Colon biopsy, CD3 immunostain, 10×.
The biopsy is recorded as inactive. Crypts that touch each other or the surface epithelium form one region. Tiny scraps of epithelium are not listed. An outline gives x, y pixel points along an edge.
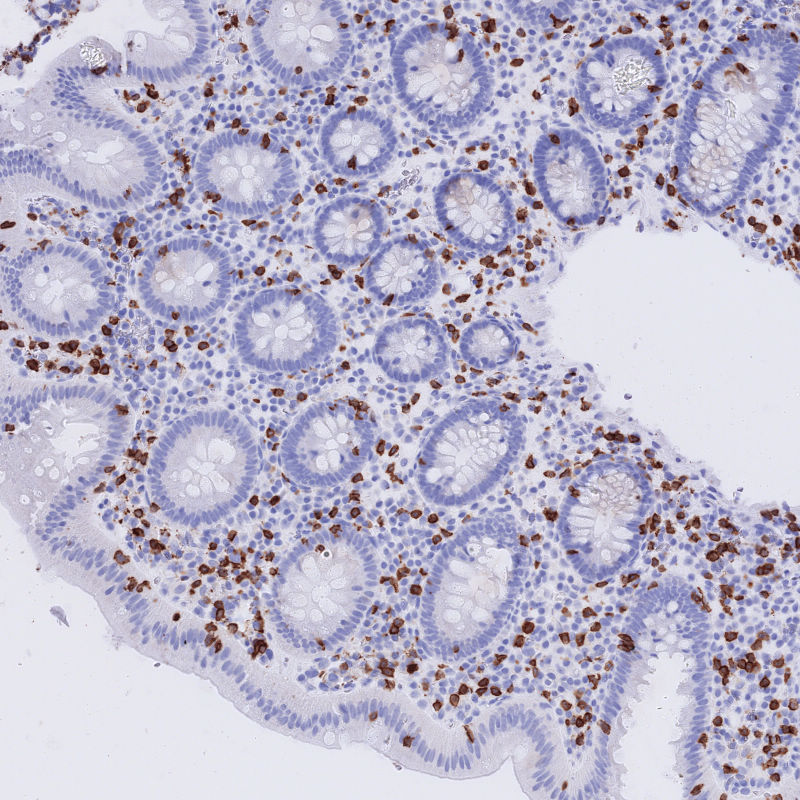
Epithelium makes up about 50% of the tissue, in 23 regions, 6 cut by the border.
Epithelium:
(209, 0) (143, 0) (152, 17) (172, 23) (161, 36) (131, 30) (122, 51) (87, 36) (53, 62) (6, 115) (0, 109) (0, 314) (11, 326) (52, 341) (84, 339) (114, 309) (115, 283) (103, 261) (84, 246) (31, 232) (19, 204) (29, 195) (56, 194) (119, 212) (155, 196) (166, 178) (166, 157) (109, 91) (143, 86) (153, 92) (198, 77) (217, 44); excluding (76, 280) (77, 282) (69, 287) (67, 286) (64, 289) (60, 297) (63, 304) (59, 310) (54, 310) (49, 304) (46, 304) (43, 301) (42, 296) (50, 287) (50, 283) (52, 281) (59, 280) (63, 282) (68, 278); excluding (123, 145) (122, 150) (111, 156) (109, 161) (105, 164) (89, 162) (85, 156) (81, 155) (82, 152) (94, 153) (102, 143) (118, 140)
(252, 1) (250, 45) (265, 75) (302, 88) (340, 76) (354, 50) (353, 29) (340, 0); excluding (286, 4) (291, 4) (294, 11) (298, 14) (301, 12) (303, 4) (314, 7) (316, 9) (316, 19) (313, 26) (325, 26) (333, 30) (334, 37) (331, 40) (320, 39) (318, 42) (323, 48) (325, 56) (323, 62) (318, 63) (313, 59) (314, 48) (309, 42) (306, 42) (302, 49) (299, 49) (295, 42) (282, 43) (281, 35) (284, 31) (284, 22) (287, 19) (283, 13)
(334, 114) (321, 134) (322, 155) (328, 164) (347, 177) (373, 177) (386, 171) (395, 160) (398, 132) (392, 121) (370, 108) (349, 107)
(414, 27) (391, 52) (399, 98) (428, 126) (471, 126) (487, 108) (495, 84) (487, 57) (472, 35) (447, 22)
(502, 0) (517, 21) (529, 28) (556, 29) (565, 24) (584, 1)
(650, 39) (606, 39) (579, 62) (576, 94) (583, 111) (598, 127) (607, 131) (627, 130) (658, 102) (668, 83) (668, 73) (660, 50)
(636, 0) (645, 8) (655, 13) (660, 13) (667, 11) (672, 8) (681, 7) (685, 0)
(789, 27) (740, 34) (694, 82) (669, 175) (680, 202) (705, 219) (733, 209) (784, 141) (799, 82) (799, 35)
(180, 237) (148, 253) (137, 275) (137, 289) (152, 313) (180, 324) (196, 323) (225, 306) (236, 271) (230, 254) (216, 244)
(202, 147) (195, 165) (195, 183) (217, 210) (238, 217) (260, 217) (287, 206) (301, 189) (289, 148) (266, 133) (230, 130)
(318, 216) (312, 231) (315, 246) (334, 264) (365, 264) (365, 283) (374, 298) (387, 305) (405, 305) (437, 294) (441, 270) (436, 255) (412, 236) (384, 243) (386, 219) (378, 204) (366, 198) (344, 197)
(464, 170) (436, 189) (435, 214) (460, 246) (479, 253) (496, 252) (515, 235) (513, 201) (494, 179)
(546, 132) (533, 152) (533, 175) (548, 210) (575, 228) (601, 220) (609, 204) (609, 179) (596, 147) (572, 129)
(0, 377) (1, 503) (20, 525) (40, 567) (54, 570) (93, 597) (118, 645) (208, 680) (246, 717) (296, 740) (339, 749) (344, 734) (349, 744) (368, 744) (397, 768) (454, 780) (489, 776) (510, 759) (529, 799) (626, 799) (620, 790) (627, 769) (613, 753) (627, 733) (623, 719) (632, 716) (628, 700) (641, 700) (638, 686) (648, 685) (644, 676) (654, 672) (649, 659) (658, 659) (660, 652) (671, 658) (680, 653) (685, 661) (692, 660) (682, 671) (688, 676) (676, 690) (688, 699) (677, 722) (682, 734) (673, 742) (682, 799) (724, 799) (715, 792) (709, 775) (713, 610) (704, 594) (681, 576) (669, 575) (638, 593) (618, 636) (593, 749) (583, 768) (570, 774) (559, 751) (555, 717) (538, 705) (510, 703) (473, 727) (442, 731) (401, 699) (309, 692) (252, 666) (214, 624) (169, 616) (152, 595) (148, 580) (136, 574) (130, 559) (109, 544) (93, 519) (94, 498) (127, 453) (133, 424) (129, 405) (104, 383); excluding (96, 425) (98, 427) (98, 432) (91, 433) (88, 437) (93, 438) (97, 443) (97, 446) (91, 450) (84, 451) (74, 456) (71, 461) (74, 465) (70, 470) (68, 470) (64, 466) (64, 460) (66, 458) (65, 452) (55, 453) (55, 448) (50, 439) (60, 435) (65, 428) (63, 424) (64, 421) (66, 423) (81, 422)
(320, 296) (291, 287) (256, 296) (234, 325) (242, 360) (265, 372) (298, 373) (332, 352) (340, 336) (340, 323) (334, 309); excluding (303, 307) (300, 315) (306, 323) (311, 325) (310, 331) (303, 338) (294, 339) (288, 337) (285, 340) (284, 349) (279, 353) (275, 350) (275, 340) (273, 338) (268, 339) (263, 347) (258, 345) (258, 341) (267, 334) (268, 329) (256, 322) (256, 315) (266, 314) (276, 328) (283, 323) (285, 317) (295, 306) (299, 304)
(386, 325) (373, 346) (373, 362) (388, 378) (400, 384) (416, 384) (431, 379) (446, 367) (449, 345) (436, 323) (402, 319)
(477, 321) (463, 333) (460, 351) (469, 366) (483, 370) (506, 366) (516, 354) (518, 345) (511, 328) (497, 319)
(224, 409) (185, 417) (149, 449) (149, 508) (172, 524) (199, 530) (239, 509) (255, 486) (262, 451) (248, 425); excluding (204, 436) (207, 436) (210, 441) (226, 440) (237, 453) (237, 457) (231, 463) (225, 464) (225, 470) (221, 475) (228, 483) (228, 491) (225, 494) (215, 489) (210, 496) (193, 496) (186, 491) (188, 485) (195, 483) (195, 470) (189, 465) (188, 459) (195, 455) (196, 443)
(352, 399) (322, 401) (296, 420) (282, 449) (284, 468) (293, 479) (328, 488) (358, 473) (372, 454) (377, 431) (373, 415)
(517, 411) (494, 399) (475, 399) (450, 412) (418, 457) (417, 483) (427, 499) (444, 507) (463, 506) (493, 490) (524, 449) (526, 424); excluding (439, 446) (445, 442) (449, 443) (458, 450) (460, 450) (461, 448) (467, 448) (468, 446) (472, 446) (474, 448) (474, 452) (470, 459) (464, 465) (457, 467) (454, 460) (455, 457) (450, 454) (441, 453) (439, 450)
(642, 463) (623, 457) (591, 463) (567, 490) (557, 528) (577, 574) (608, 578) (637, 556) (654, 507) (654, 488)
(372, 535) (342, 523) (322, 528) (272, 571) (264, 612) (284, 653) (329, 657) (357, 634) (383, 580); excluding (322, 581) (328, 583) (331, 588) (329, 597) (338, 606) (337, 611) (332, 614) (324, 612) (312, 598) (313, 589)
(511, 516) (464, 525) (431, 564) (417, 643) (427, 658) (444, 665) (465, 661) (489, 648) (508, 624) (531, 568) (528, 541); excluding (451, 562) (456, 560) (467, 565) (471, 570) (471, 572) (476, 576) (478, 575) (483, 576) (484, 581) (481, 584) (479, 584) (474, 591) (470, 590) (467, 592) (456, 591) (455, 589) (458, 585) (469, 586) (470, 577) (465, 573) (461, 574) (455, 572) (451, 568); excluding (490, 547) (494, 547) (497, 549) (506, 549) (510, 554) (512, 560) (512, 567) (509, 571) (505, 573) (502, 578) (498, 576) (492, 567) (489, 567) (484, 563) (479, 562) (479, 558) (484, 556) (486, 550)